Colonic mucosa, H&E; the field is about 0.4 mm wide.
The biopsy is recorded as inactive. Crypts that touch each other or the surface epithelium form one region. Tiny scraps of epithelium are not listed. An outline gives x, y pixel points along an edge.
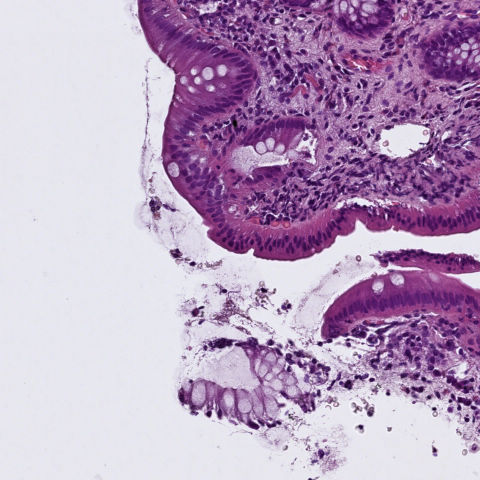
Epithelium:
(137, 0) (149, 46) (175, 76) (164, 123) (162, 163) (174, 188) (202, 218) (215, 243) (239, 255) (251, 251) (257, 259) (292, 262) (329, 248) (339, 236) (353, 233) (357, 222) (376, 233) (393, 230) (420, 237) (479, 229) (479, 189) (451, 205) (351, 203) (296, 227) (255, 224) (248, 205) (257, 192) (306, 177) (314, 170) (319, 144) (314, 125) (286, 117) (238, 135) (208, 136) (212, 121) (228, 115) (252, 93) (258, 76) (254, 61) (228, 43) (206, 37) (171, 0)
(261, 0) (322, 17) (344, 36) (363, 41) (380, 36) (396, 13) (394, 0)
(479, 21) (444, 25) (424, 38) (416, 52) (419, 67) (440, 81) (460, 83) (478, 80)
(479, 260) (465, 253) (421, 249) (388, 256) (392, 269) (359, 282) (333, 303) (323, 318) (321, 334) (331, 341) (344, 336) (362, 319) (384, 319) (413, 311) (457, 315) (479, 326) (479, 289) (458, 278) (479, 271)
(308, 393) (288, 355) (251, 338) (239, 341) (235, 346) (249, 362) (250, 375) (255, 380) (253, 389) (222, 386) (199, 378) (184, 385) (178, 398) (195, 412) (214, 413) (256, 430) (274, 424) (287, 402) (304, 404)
Epithelium makes up about 40% of the tissue, in 5 regions, 4 cut by the border.